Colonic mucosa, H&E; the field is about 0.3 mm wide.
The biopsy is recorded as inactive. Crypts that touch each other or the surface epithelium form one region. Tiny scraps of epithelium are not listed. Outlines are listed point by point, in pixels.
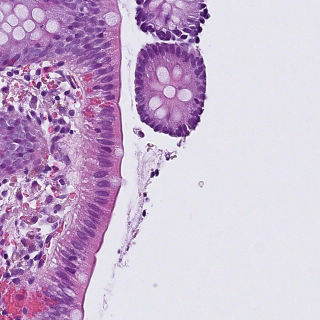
Epithelium makes up about 60% of the tissue, in 4 regions, 3 cut by the border.
Epithelium:
16,113 0,112 0,180 37,167 46,153 41,131
0,0 0,69 58,61 83,87 78,200 37,282 28,317 84,319 86,291 123,183 119,0
149,44 136,61 136,110 156,132 184,137 195,129 204,112 206,66 197,52 183,45
135,0 137,21 145,30 161,36 196,35 209,15 207,0